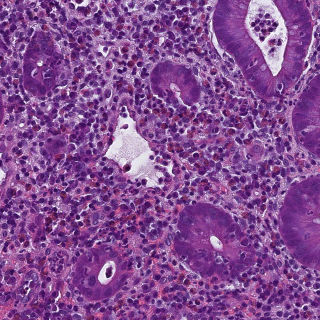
Colon biopsy, H&E, 10×.
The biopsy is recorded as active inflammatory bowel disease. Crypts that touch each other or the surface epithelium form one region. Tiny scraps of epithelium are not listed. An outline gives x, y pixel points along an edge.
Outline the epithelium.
37,31 23,58 22,81 28,91 42,97 55,88 64,59 50,35
159,64 151,75 152,88 159,97 173,105 193,105 199,100 202,90 191,70 171,61
217,0 213,30 219,44 234,58 258,96 279,98 304,70 313,36 313,21 305,1 271,0 285,25 283,56 279,69 274,71 248,28 253,0
317,77 296,103 292,115 292,124 298,142 319,158 319,77
106,245 83,255 72,277 76,288 94,301 116,294 126,286 132,273 132,267 123,254
183,210 173,251 205,278 226,282 254,263 252,241 226,212 209,203 196,203
310,178 288,192 280,210 280,231 295,258 319,270 319,178
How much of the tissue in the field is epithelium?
About 20%.